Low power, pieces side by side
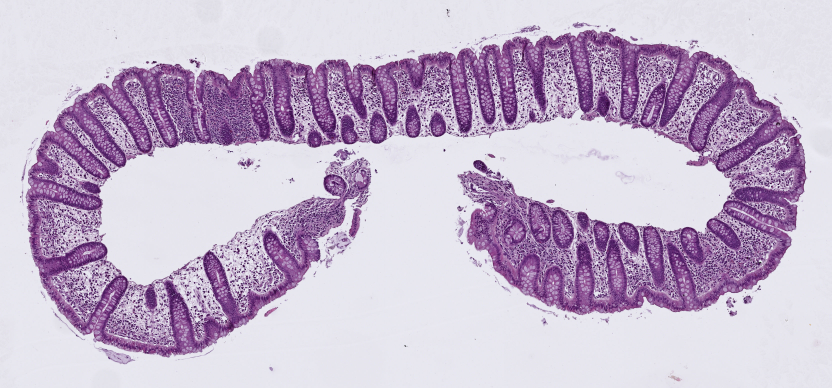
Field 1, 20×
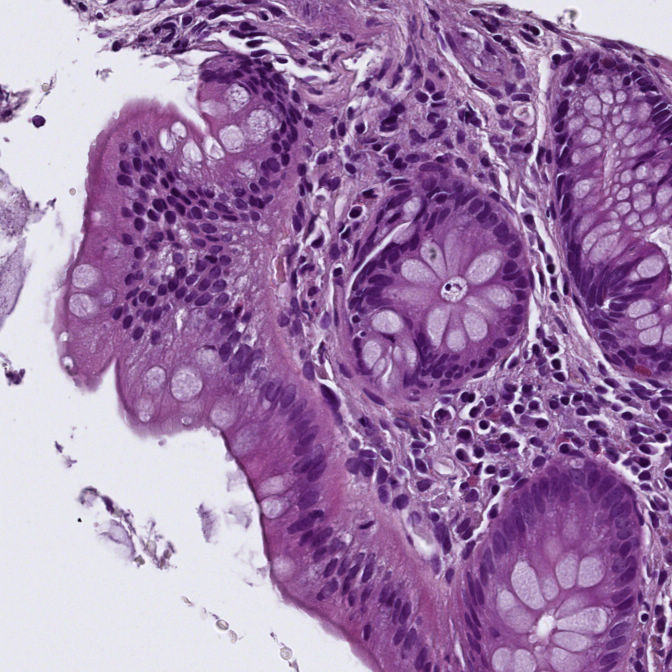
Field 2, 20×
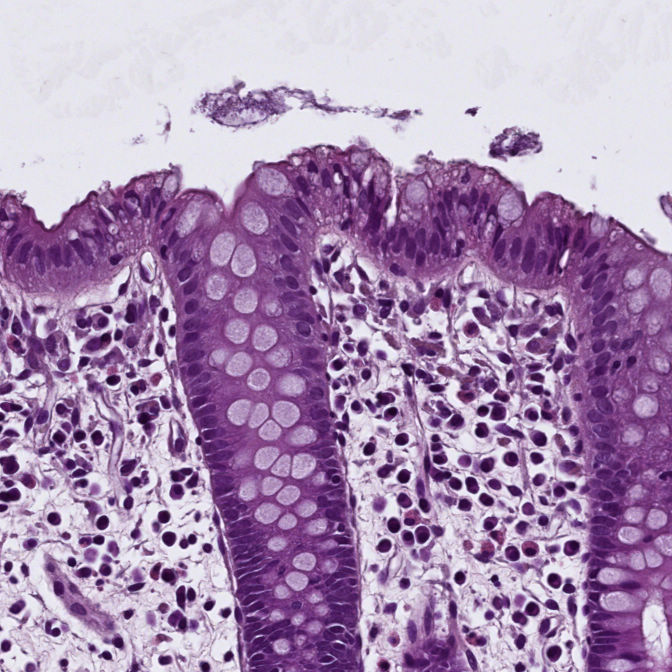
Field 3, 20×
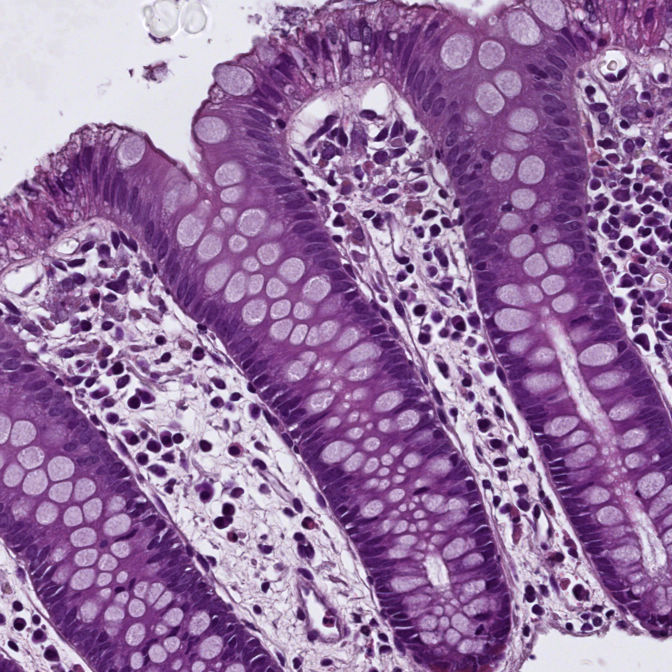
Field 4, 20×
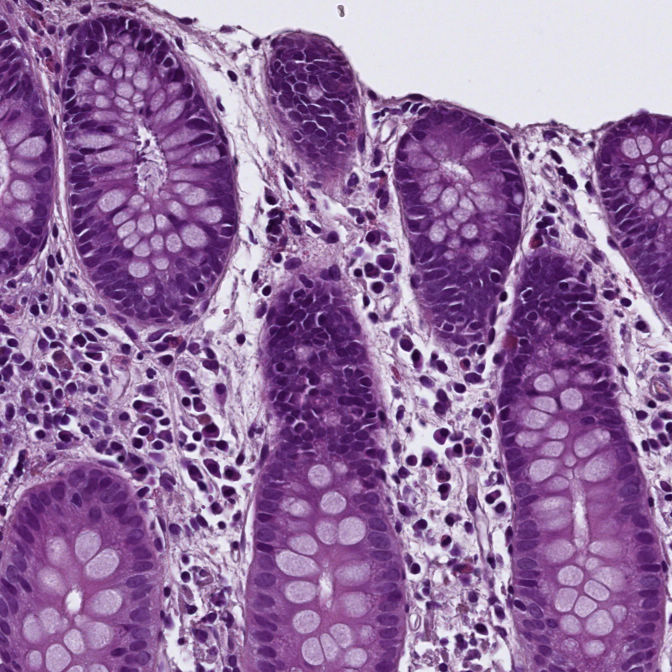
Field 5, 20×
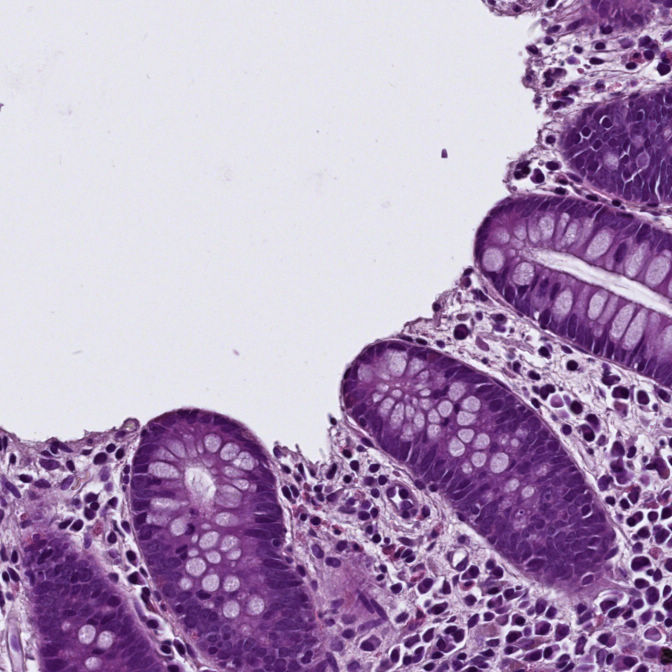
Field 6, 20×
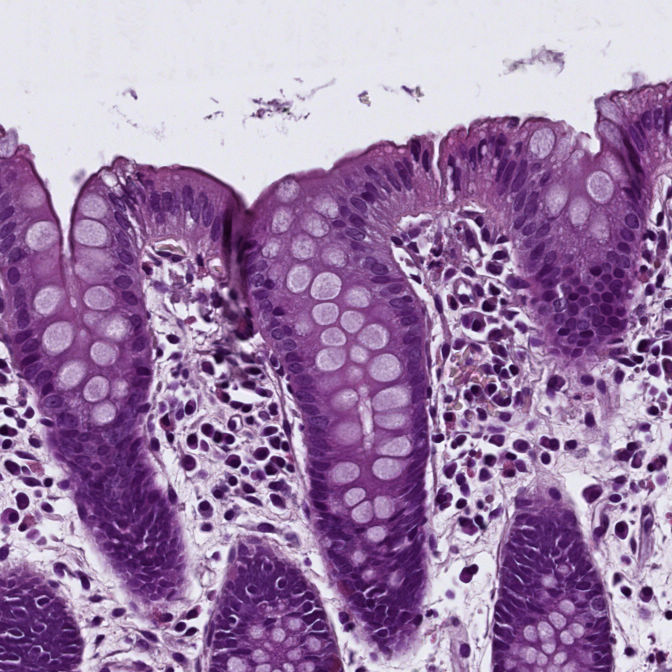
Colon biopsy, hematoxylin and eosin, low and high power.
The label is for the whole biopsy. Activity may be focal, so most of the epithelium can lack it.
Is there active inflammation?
Colonic mucosa without active inflammation.